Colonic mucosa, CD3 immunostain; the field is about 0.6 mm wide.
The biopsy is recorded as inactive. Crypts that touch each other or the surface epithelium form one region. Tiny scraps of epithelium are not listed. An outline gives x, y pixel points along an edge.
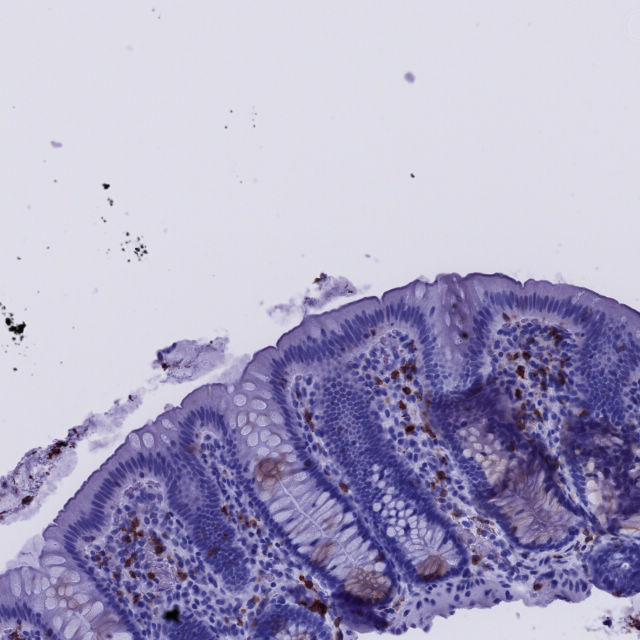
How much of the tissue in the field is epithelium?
About 60%.
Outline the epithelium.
639,313 574,285 475,273 415,281 305,319 242,370 199,387 126,437 25,563 0,576 0,634 32,627 47,639 145,639 85,554 136,481 163,486 224,586 250,587 249,562 200,458 205,433 222,440 268,529 331,590 342,623 382,628 401,583 303,441 288,398 298,374 317,381 320,432 408,579 428,585 459,576 468,564 461,533 342,365 391,329 417,341 424,414 477,507 509,541 558,550 589,526 639,540 639,453 620,444 623,392 639,375; excluding 505,321 539,317 568,327 580,341 576,360 579,406 567,425 563,443 581,505 572,501 558,484 546,447 515,433 496,386 485,379 495,329
163,624 168,639 218,639 187,609 170,614
253,624 254,639 334,639 323,619 291,606 274,607
611,543 598,550 589,561 593,582 616,596 629,596 639,592 639,547 632,543